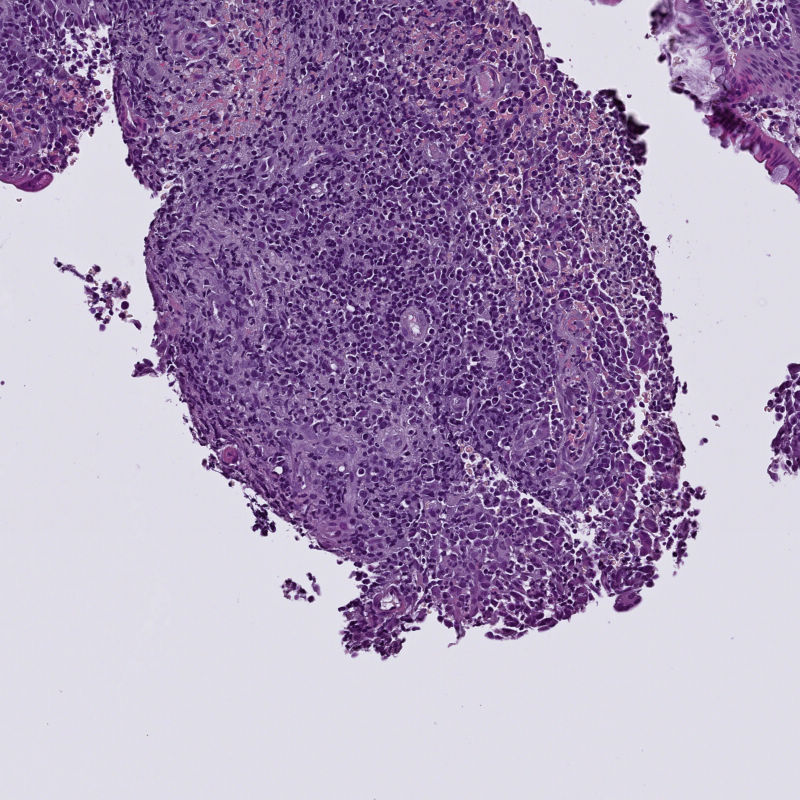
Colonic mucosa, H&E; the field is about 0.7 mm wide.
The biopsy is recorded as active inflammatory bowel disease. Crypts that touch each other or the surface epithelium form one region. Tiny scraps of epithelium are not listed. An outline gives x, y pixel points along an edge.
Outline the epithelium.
674,0 672,13 677,27 686,38 697,41 715,85 710,103 713,114 708,123 711,133 723,144 747,152 775,182 799,197 799,160 736,109 737,103 764,94 799,102 799,0 785,0 794,31 790,45 757,45 734,61 704,0
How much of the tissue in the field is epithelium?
Under 5%.